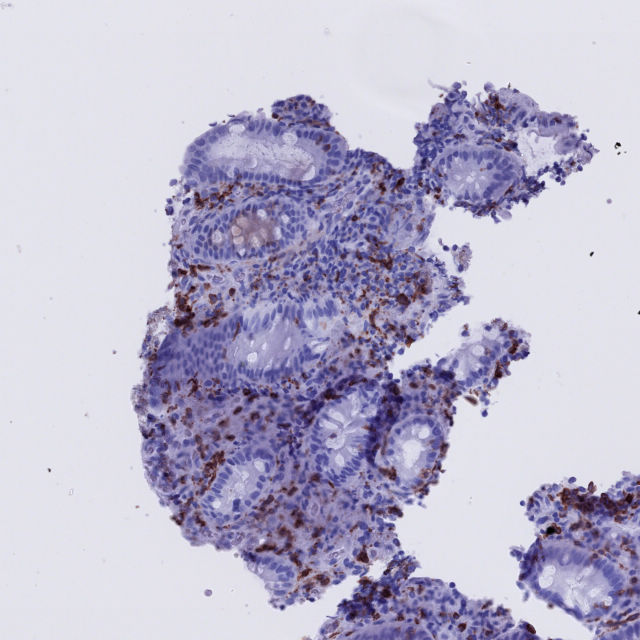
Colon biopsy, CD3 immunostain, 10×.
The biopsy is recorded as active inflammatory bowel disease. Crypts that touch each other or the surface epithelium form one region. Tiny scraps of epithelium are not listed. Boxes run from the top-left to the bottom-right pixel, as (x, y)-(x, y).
Epithelium:
(184, 114)-(347, 189)
(497, 87)-(580, 155)
(181, 200)-(310, 262)
(432, 146)-(521, 204)
(148, 298)-(363, 412)
(307, 377)-(443, 490)
(436, 324)-(509, 390)
(200, 446)-(277, 528)
(241, 549)-(295, 601)
(344, 624)-(431, 639)
(521, 544)-(625, 622)
Epithelium makes up about 35% of the tissue, in 11 regions, 1 cut by the border.